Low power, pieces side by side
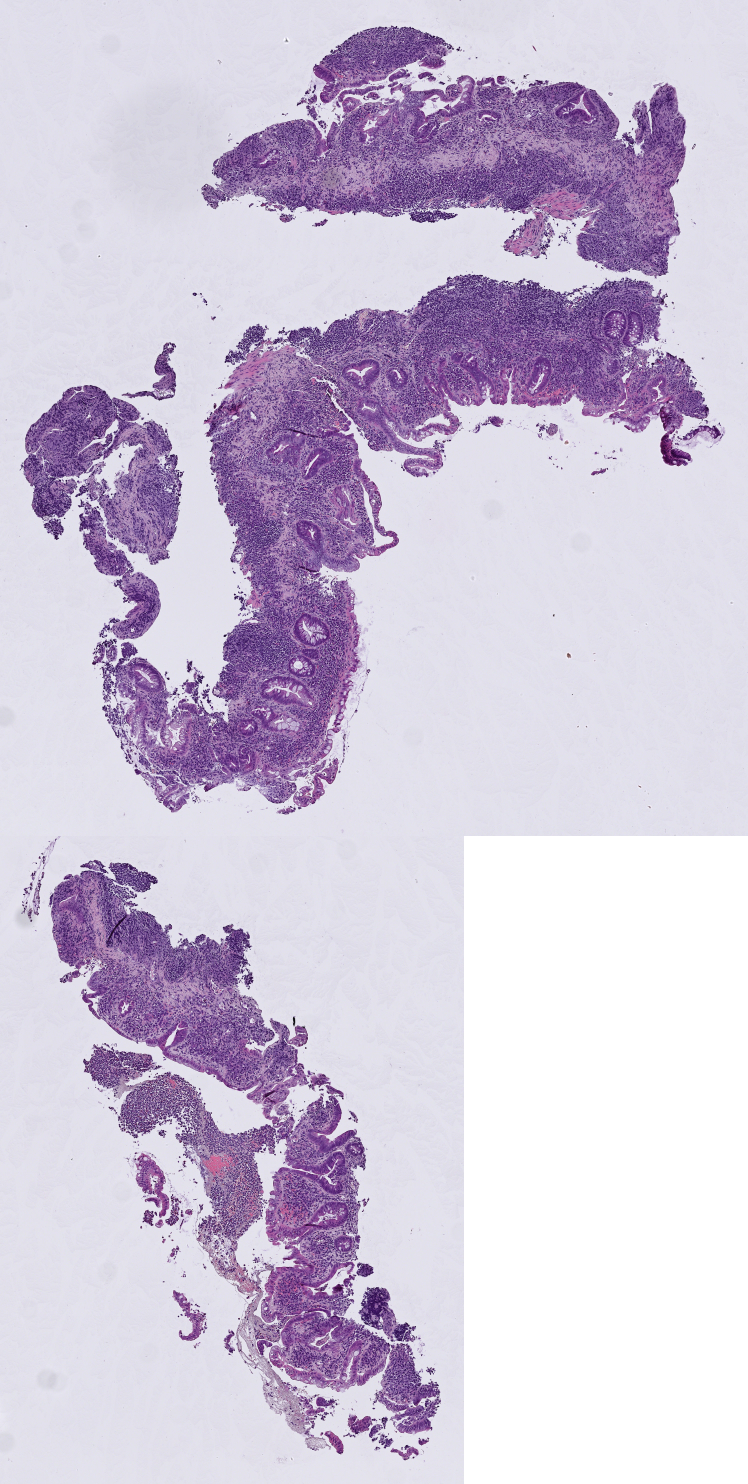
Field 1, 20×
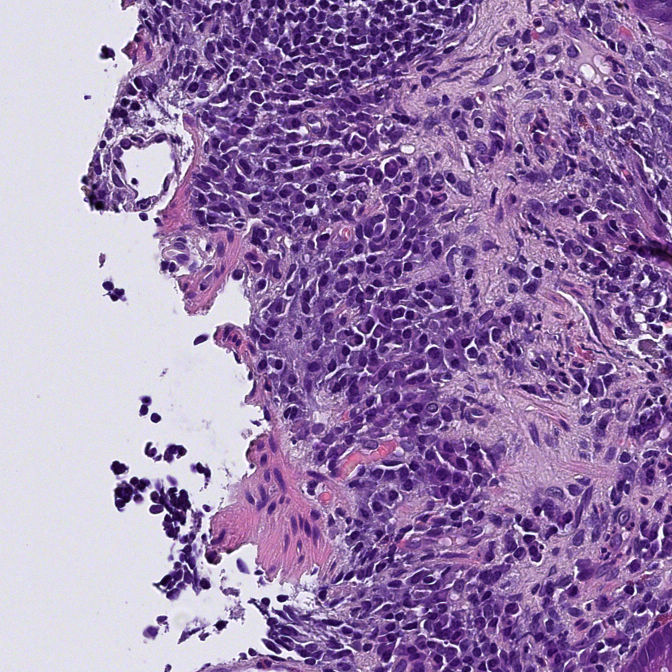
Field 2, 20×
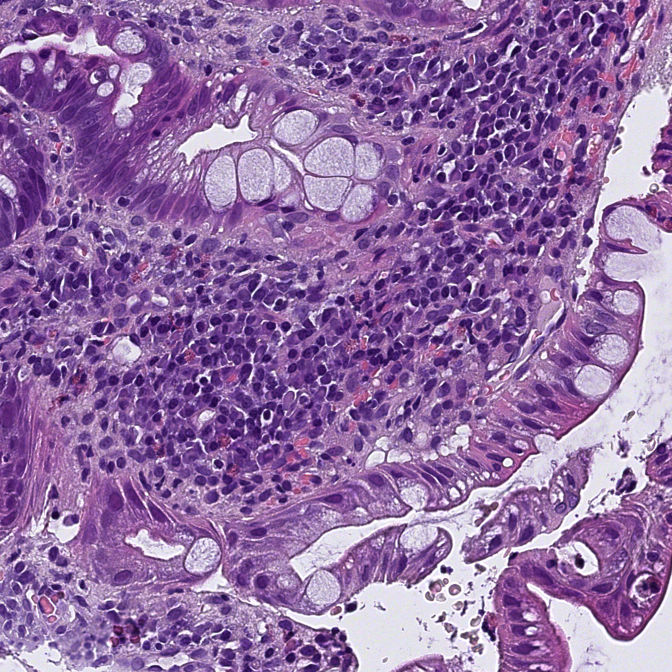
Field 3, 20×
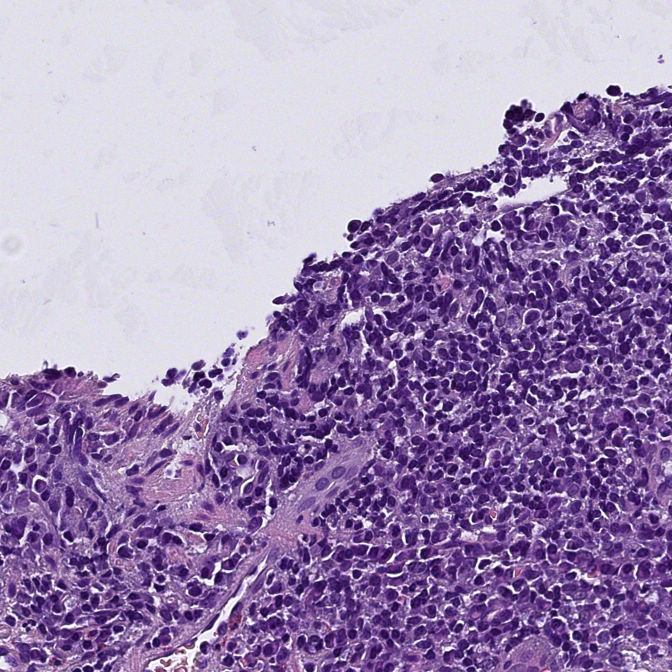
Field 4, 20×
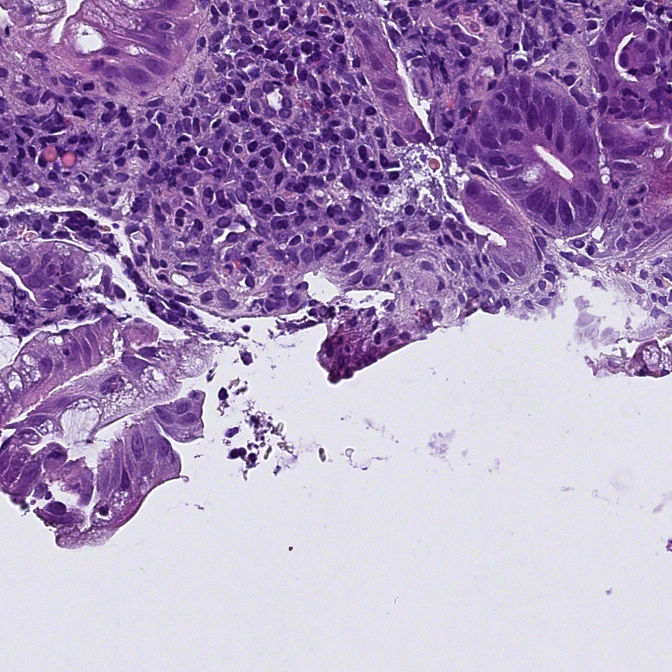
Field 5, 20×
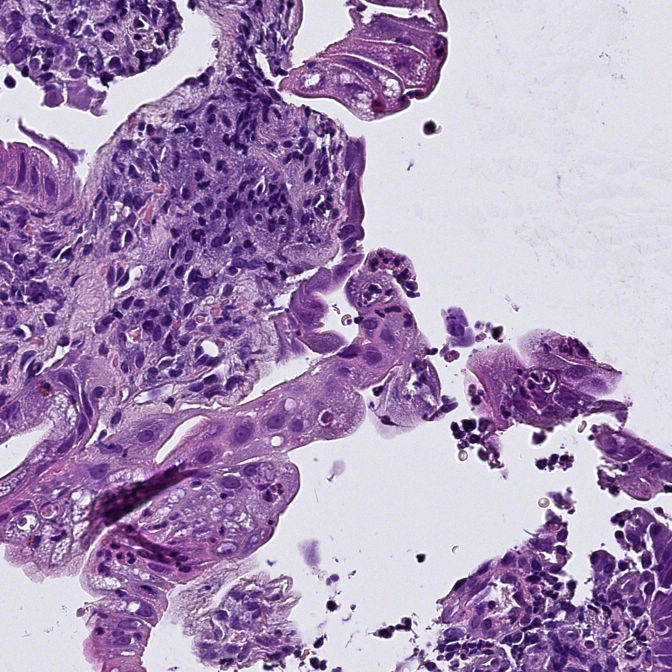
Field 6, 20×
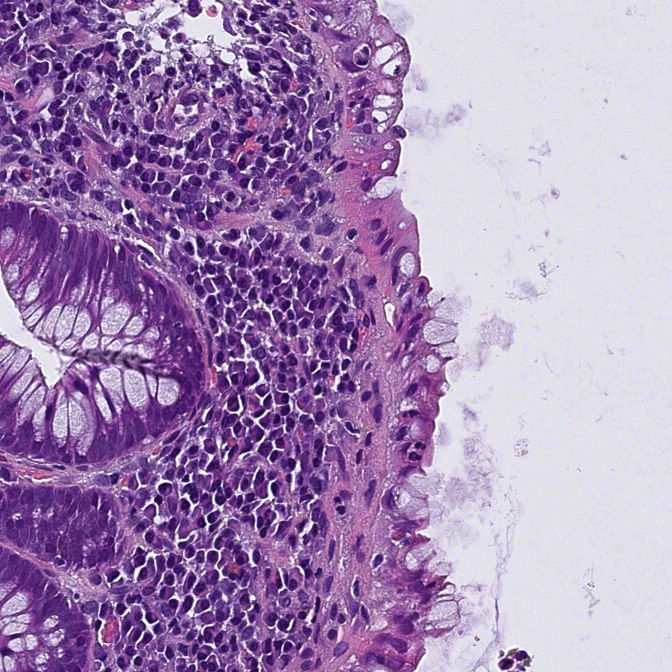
Colon biopsy, hematoxylin and eosin, low and high power.
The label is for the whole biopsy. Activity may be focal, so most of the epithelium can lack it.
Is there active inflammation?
Inflammatory bowel disease, active.